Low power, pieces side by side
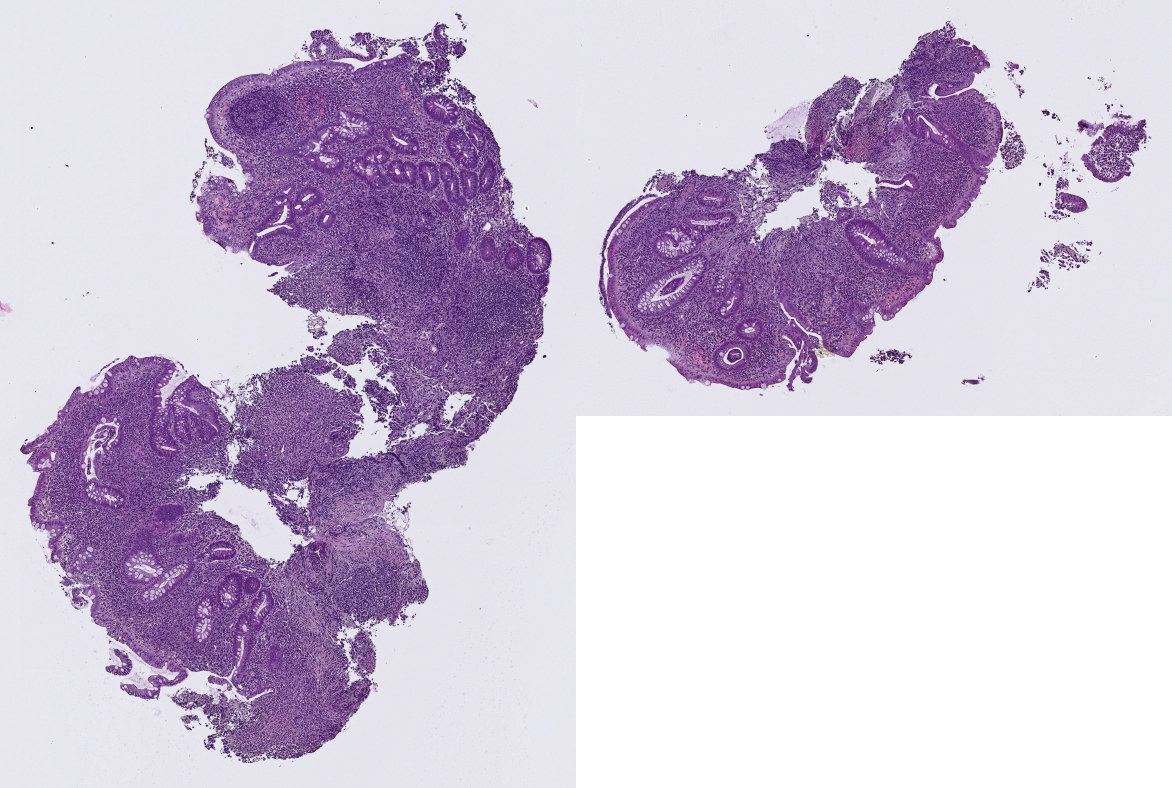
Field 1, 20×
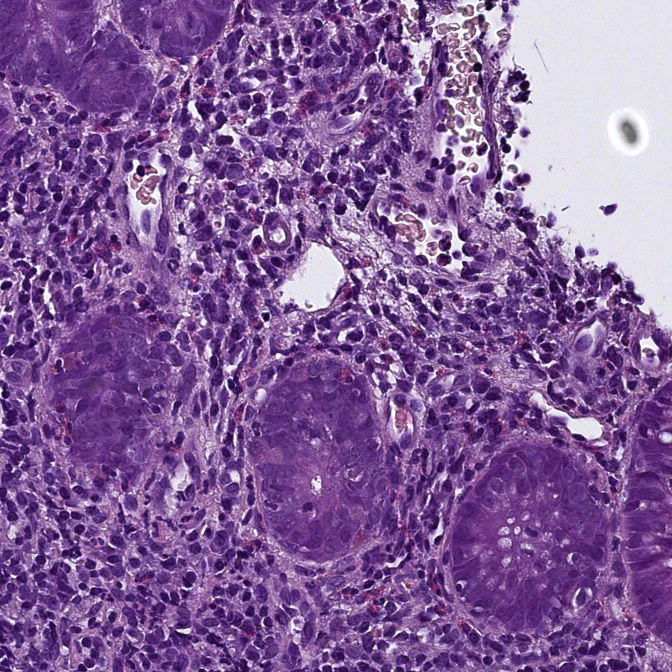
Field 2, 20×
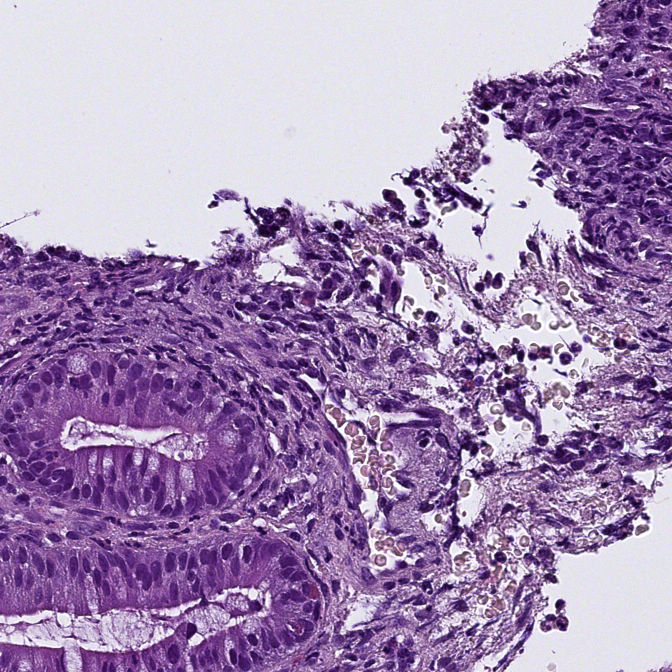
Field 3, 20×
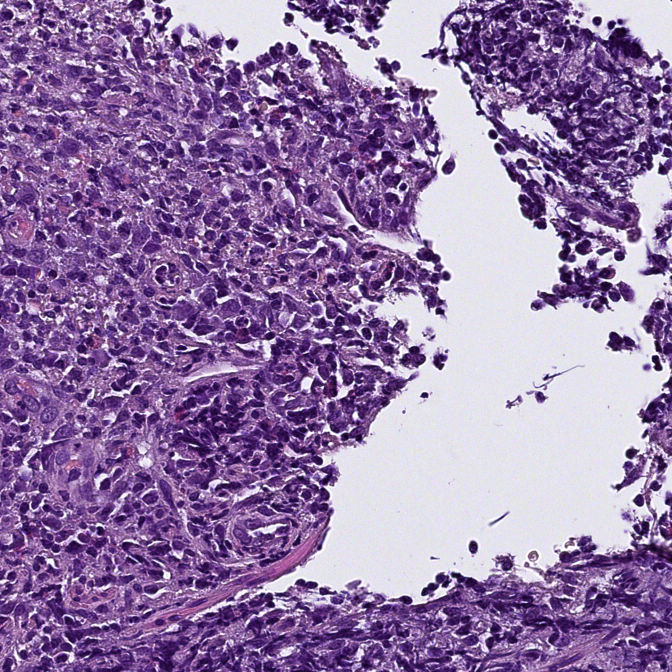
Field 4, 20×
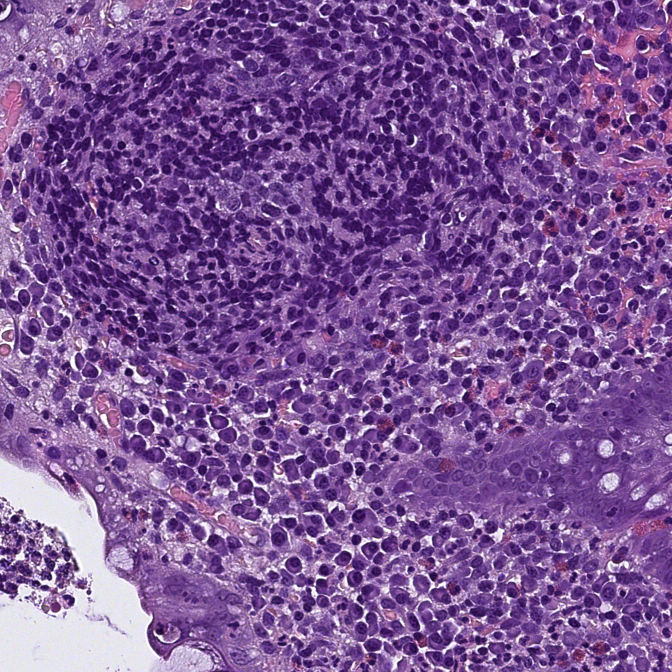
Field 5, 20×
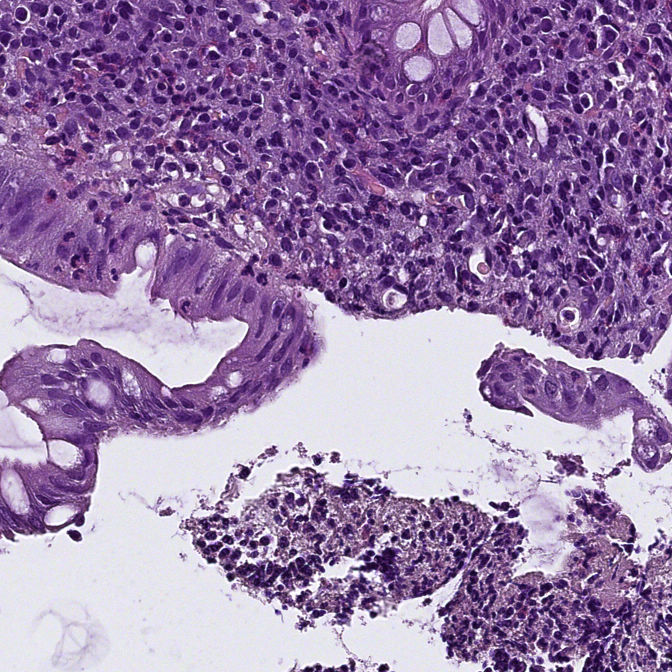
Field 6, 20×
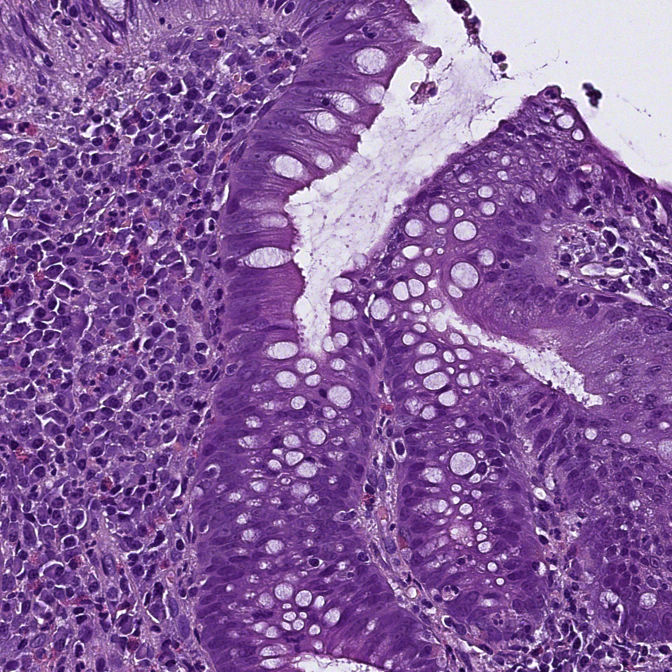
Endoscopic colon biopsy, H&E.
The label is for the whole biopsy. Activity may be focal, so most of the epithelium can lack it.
Colonic mucosa with active inflammation (intraepithelial neutrophils), in inflammatory bowel disease.